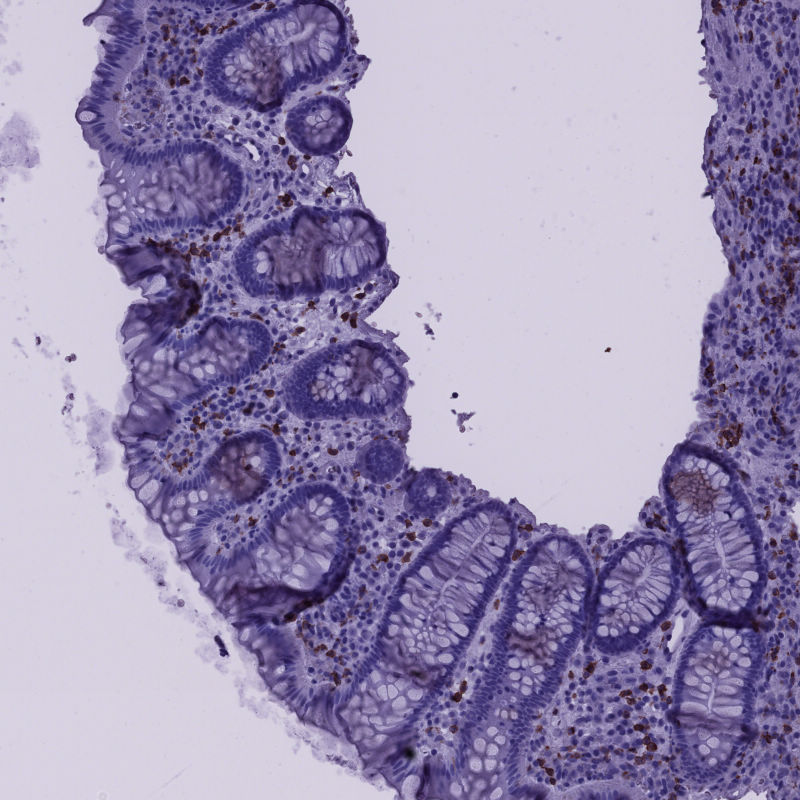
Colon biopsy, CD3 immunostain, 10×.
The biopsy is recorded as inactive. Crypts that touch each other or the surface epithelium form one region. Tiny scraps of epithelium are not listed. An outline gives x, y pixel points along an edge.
Epithelium:
102,0 90,16 99,33 97,63 74,119 102,168 105,255 138,296 119,332 130,374 123,390 127,410 116,417 113,435 122,448 128,494 230,627 234,646 253,660 265,692 300,724 351,747 362,777 382,782 400,799 648,799 615,783 554,792 530,777 528,746 584,637 602,655 629,656 673,615 684,591 698,621 681,652 666,716 689,784 709,786 727,775 757,738 758,686 769,642 756,611 769,564 733,462 691,439 668,457 659,482 673,541 639,536 598,574 580,541 567,533 542,536 511,574 485,663 447,751 421,755 420,726 454,681 513,562 519,520 503,501 493,498 452,518 399,576 371,648 347,686 309,679 293,632 270,620 287,616 336,571 352,520 345,495 327,482 304,483 251,539 226,549 215,540 216,525 272,486 283,464 276,439 261,429 227,438 186,475 173,473 155,450 188,408 260,372 273,337 254,319 222,316 193,334 176,333 187,292 138,239 210,228 241,204 245,173 204,140 146,144 119,122 127,80 145,48 149,7 226,10 255,0
342,12 326,0 295,0 210,47 205,81 220,102 269,114 301,86 325,82 348,51
318,96 288,113 287,136 298,150 309,156 332,157 347,140 352,116 339,99
382,225 359,208 303,207 248,236 232,265 253,297 289,300 340,292 368,281 385,263
408,376 382,345 354,339 313,352 290,371 282,389 290,411 307,420 368,419 402,404
377,436 360,448 355,467 368,480 385,483 394,479 401,471 404,455 389,439
427,469 408,478 402,484 401,491 404,506 409,512 422,518 434,518 450,504 451,489 443,476 434,469
Epithelium makes up about 50% of the tissue, in 7 regions, 2 cut by the border.